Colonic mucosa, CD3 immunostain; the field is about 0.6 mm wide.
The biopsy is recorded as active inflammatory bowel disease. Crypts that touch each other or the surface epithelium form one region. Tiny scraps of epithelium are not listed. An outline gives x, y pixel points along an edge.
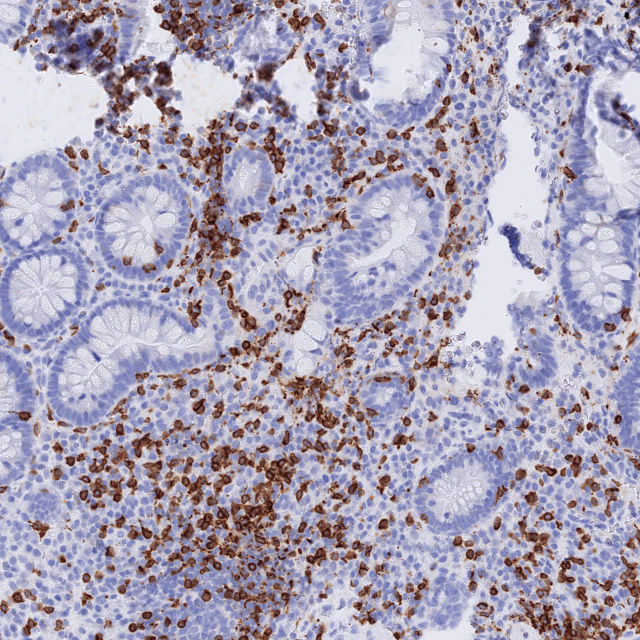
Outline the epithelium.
(35, 0) (0, 0) (0, 5) (11, 7) (18, 13) (14, 19) (7, 20) (3, 16) (5, 10) (3, 8) (1, 10) (0, 43) (8, 46) (24, 32)
(149, 0) (116, 0) (115, 26) (118, 38) (112, 54) (114, 66) (124, 66) (132, 60) (144, 42) (149, 27) (149, 20) (146, 15) (146, 6)
(262, 11) (237, 31) (233, 48) (241, 59) (253, 64) (259, 80) (270, 83) (293, 55) (295, 39) (281, 17)
(360, 0) (367, 29) (364, 39) (356, 48) (350, 91) (356, 100) (367, 101) (370, 98) (368, 90) (360, 85) (361, 79) (371, 84) (383, 78) (383, 71) (373, 64) (372, 59) (383, 45) (391, 41) (396, 25) (409, 26) (415, 21) (422, 27) (426, 40) (440, 38) (446, 43) (446, 49) (442, 52) (425, 46) (421, 48) (427, 58) (421, 72) (416, 76) (416, 84) (408, 87) (400, 100) (383, 98) (373, 105) (375, 112) (390, 126) (402, 128) (419, 123) (441, 99) (453, 68) (458, 46) (458, 16) (454, 1)
(608, 38) (590, 42) (582, 58) (564, 153) (565, 195) (554, 233) (565, 307) (589, 335) (612, 335) (628, 321) (638, 283) (639, 184) (626, 207) (604, 173) (595, 171) (599, 131) (599, 137) (639, 175) (639, 120) (631, 115) (636, 106) (612, 89) (628, 72) (639, 74) (639, 62)
(47, 152) (25, 158) (0, 185) (0, 241) (18, 252) (0, 280) (0, 316) (29, 339) (62, 327) (81, 306) (90, 281) (82, 258) (57, 243) (77, 211) (76, 177)
(168, 173) (129, 180) (112, 192) (96, 215) (94, 235) (109, 268) (126, 279) (155, 278) (174, 265) (191, 238) (194, 211) (190, 194)
(253, 146) (238, 148) (220, 177) (218, 200) (232, 215) (246, 215) (261, 209) (274, 185) (275, 176) (270, 160)
(425, 179) (413, 173) (381, 178) (335, 228) (276, 238) (242, 266) (236, 296) (260, 326) (275, 327) (288, 305) (296, 308) (281, 343) (291, 376) (316, 372) (340, 327) (391, 312) (428, 276) (440, 252) (446, 208); excluding (415, 221) (413, 232) (407, 237) (406, 243) (394, 249) (386, 257) (381, 258) (375, 262) (371, 262) (366, 265) (354, 267) (351, 266) (355, 259) (360, 260) (362, 258) (370, 256) (374, 253) (375, 250) (382, 248) (391, 239) (393, 234) (393, 228) (391, 226) (392, 223) (398, 223) (401, 219) (407, 222) (410, 218)
(0, 350) (0, 489) (18, 480) (31, 460) (35, 445) (34, 418) (37, 409) (37, 393) (31, 374) (20, 361)
(219, 291) (206, 290) (194, 315) (136, 297) (113, 298) (97, 306) (61, 346) (50, 368) (46, 392) (57, 416) (77, 426) (92, 425) (151, 375) (192, 372) (219, 360) (227, 339) (237, 334) (234, 316)
(398, 371) (379, 373) (364, 386) (361, 408) (365, 417) (373, 424) (391, 421) (409, 404) (410, 387) (406, 378)
(532, 290) (527, 296) (521, 294) (507, 307) (517, 336) (516, 350) (503, 360) (505, 343) (493, 335) (483, 344) (485, 355) (479, 365) (495, 382) (505, 377) (520, 388) (541, 390) (557, 377) (560, 362) (556, 340) (543, 321) (544, 298) (539, 298) (539, 293)
(639, 333) (629, 350) (628, 365) (615, 384) (613, 415) (621, 443) (639, 451)
(42, 488) (29, 496) (26, 510) (37, 524) (49, 525) (59, 519) (62, 513) (62, 502) (54, 492) (47, 488)
(515, 443) (470, 446) (420, 481) (414, 504) (433, 533) (459, 534) (486, 521) (523, 462)
(457, 574) (436, 579) (426, 600) (427, 625) (432, 629) (455, 629) (468, 609) (471, 592)
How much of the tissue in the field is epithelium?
About 30%.